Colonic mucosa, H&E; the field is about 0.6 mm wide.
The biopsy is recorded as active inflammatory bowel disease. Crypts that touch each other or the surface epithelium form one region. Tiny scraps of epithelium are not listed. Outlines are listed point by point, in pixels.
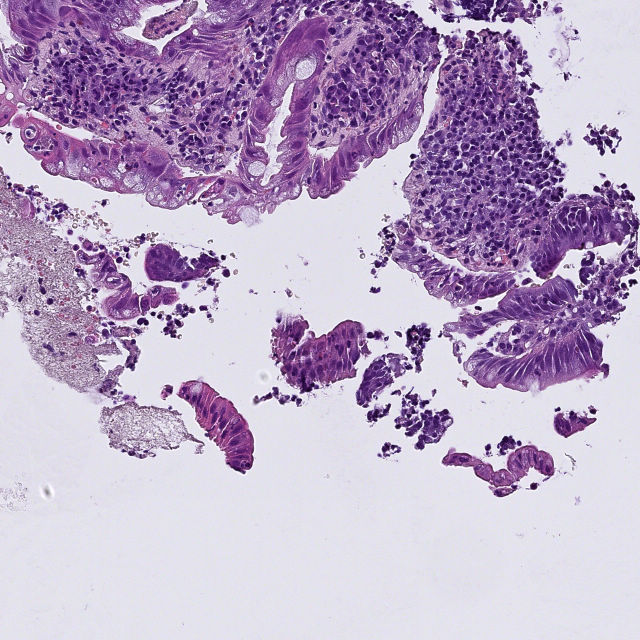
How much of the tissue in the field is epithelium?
About 30%.
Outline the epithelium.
(2, 0) (15, 43) (0, 48) (0, 129) (18, 129) (27, 149) (50, 175) (109, 192) (143, 195) (153, 207) (172, 211) (200, 203) (209, 216) (219, 214) (229, 225) (243, 222) (250, 226) (262, 213) (272, 213) (281, 203) (294, 200) (304, 188) (314, 200) (338, 193) (362, 163) (402, 143) (419, 119) (410, 108) (386, 127) (346, 140) (329, 158) (312, 156) (310, 114) (320, 91) (329, 35) (323, 20) (306, 20) (286, 39) (252, 102) (236, 171) (186, 176) (156, 146) (80, 140) (21, 114) (21, 88) (49, 31) (58, 24) (72, 24) (97, 34) (132, 58) (166, 66) (186, 62) (195, 68) (224, 59) (227, 34) (272, 0) (205, 0) (209, 15) (160, 50) (123, 30) (135, 26) (151, 6) (178, 0); excluding (292, 85) (293, 87) (288, 107) (290, 113) (283, 121) (283, 125) (280, 130) (282, 141) (276, 146) (276, 149) (279, 153) (276, 158) (276, 163) (279, 167) (279, 170) (276, 173) (269, 175) (267, 171) (270, 158) (262, 144) (266, 141) (267, 134) (271, 131) (270, 124) (279, 114) (280, 107) (287, 89) (290, 85)
(216, 261) (206, 254) (190, 258) (166, 244) (158, 244) (146, 254) (144, 263) (148, 278) (157, 285) (145, 294) (140, 294) (133, 289) (127, 277) (119, 272) (111, 256) (104, 252) (89, 255) (82, 250) (77, 254) (80, 263) (91, 267) (94, 281) (109, 292) (102, 301) (107, 315) (122, 321) (173, 303) (176, 299) (174, 289) (163, 287) (162, 282) (194, 280) (215, 266)
(401, 237) (397, 260) (415, 273) (428, 291) (470, 306) (479, 300) (501, 296) (495, 309) (466, 313) (459, 320) (460, 330) (471, 339) (503, 322) (532, 323) (554, 315) (577, 293) (575, 283) (560, 275) (542, 284) (511, 288) (500, 275) (463, 274) (431, 255) (417, 243) (412, 231) (406, 231)
(628, 224) (606, 208) (588, 209) (568, 204) (552, 221) (545, 236) (532, 246) (530, 265) (536, 274) (548, 275) (570, 250) (621, 242) (629, 232)
(185, 382) (180, 397) (192, 407) (207, 436) (225, 454) (228, 465) (245, 473) (255, 457) (254, 438) (247, 422) (231, 401) (204, 381)
(362, 325) (346, 321) (319, 337) (306, 336) (300, 323) (287, 328) (278, 339) (278, 351) (288, 382) (308, 390) (354, 377) (356, 364) (366, 351)
(604, 346) (593, 333) (583, 329) (552, 340) (522, 357) (502, 357) (482, 348) (472, 355) (467, 365) (470, 375) (486, 388) (501, 385) (523, 393) (532, 387) (543, 391) (597, 371)
(555, 470) (552, 457) (533, 446) (513, 452) (507, 458) (506, 465) (498, 469) (466, 452) (449, 452) (442, 459) (446, 466) (471, 467) (477, 477) (498, 487) (518, 482) (528, 474) (530, 468) (547, 477)
(594, 420) (586, 416) (579, 416) (573, 411) (569, 414) (567, 418) (565, 418) (560, 413) (555, 418) (553, 427) (557, 433) (567, 438) (577, 432) (582, 431) (592, 424)